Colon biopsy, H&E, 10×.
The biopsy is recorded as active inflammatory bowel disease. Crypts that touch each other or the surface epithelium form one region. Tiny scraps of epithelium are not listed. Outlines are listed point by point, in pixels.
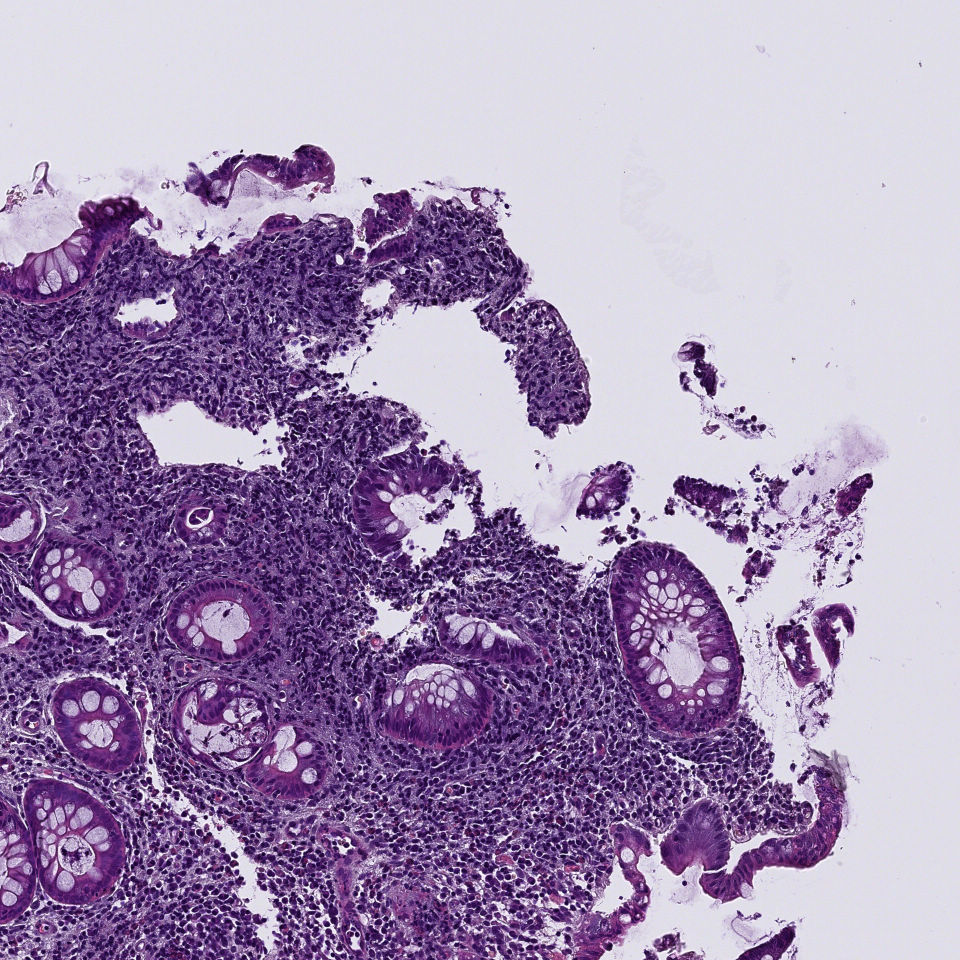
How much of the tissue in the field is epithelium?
About 25%.
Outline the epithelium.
153,213 127,197 88,202 78,228 60,245 32,253 20,265 0,266 0,294 41,303 75,293 90,280 112,239 137,221 153,223
336,167 334,161 322,149 306,145 290,158 267,154 250,157 238,155 226,159 208,174 196,167 184,183 184,188 205,205 227,205 238,177 243,172 253,172 291,190 332,178
302,222 294,215 280,213 268,218 260,227 260,231 265,234 285,232 300,227
409,193 378,193 373,197 376,207 368,207 363,212 361,226 365,231 365,241 373,248 367,255 369,263 410,256 415,251 417,241 412,234 392,236 404,228 415,214 415,204
686,344 681,350 682,356 693,365 693,374 702,388 709,393 714,392 718,381 715,370 705,360 704,349 696,342
0,496 0,551 17,553 34,543 44,520 36,505
213,500 195,497 177,514 175,528 186,544 204,546 223,535 228,518 224,509
415,450 376,463 360,477 353,490 355,521 374,555 401,569 412,563 404,552 408,529 393,505 408,495 432,497 448,485 452,475 446,463
622,462 592,473 592,479 577,508 580,515 599,520 625,504 632,479
674,484 673,491 689,504 705,510 704,516 708,527 718,534 726,532 731,538 746,539 747,529 744,526 733,526 729,523 730,516 741,512 740,506 735,503 728,510 722,509 725,501 737,496 735,490 689,476 683,476
869,475 859,478 848,490 843,491 838,495 838,510 843,516 846,516 857,508 863,494 871,486 872,479
47,533 31,569 32,588 39,599 73,622 88,623 109,615 125,591 113,557 82,538 59,530
173,602 166,618 170,636 185,653 205,660 247,658 265,644 275,622 266,598 234,579 202,580; excluding 213,605 238,606 246,616 247,628 240,637 233,641 230,647 221,639 213,636 206,628 206,611
440,618 440,640 454,654 504,666 528,666 535,660 530,647 497,632 486,618 469,609 452,608
640,542 621,557 611,584 626,674 660,725 686,736 710,731 734,714 744,660 732,623 684,554; excluding 686,630 695,636 702,658 703,671 691,685 677,684 666,665 665,641 672,641 675,632
760,551 756,551 750,557 744,567 743,574 748,584 752,583 754,576 761,578 765,577 773,566 772,561 762,560 762,554
791,619 776,629 775,638 787,670 799,685 804,686 813,681 818,672 808,641 809,632 803,624
842,604 833,604 821,609 815,615 813,621 815,635 833,668 836,668 841,661 840,633 842,631 850,633 855,625 852,614
66,683 54,697 52,713 69,752 100,770 115,772 131,764 143,736 124,697 93,678
176,701 172,734 190,757 221,772 243,768 256,789 276,799 301,799 324,784 330,763 323,744 291,717 273,720 247,684 199,680; excluding 186,721 189,720 196,724 210,727 228,725 244,740 233,750 212,751 208,753 192,745 191,733 186,726
377,678 369,696 371,716 395,738 444,749 470,740 489,717 487,687 451,662 395,664
843,778 827,760 822,766 810,767 797,782 803,784 810,774 816,775 819,817 813,827 796,836 765,841 746,852 730,872 726,868 731,855 730,836 720,809 708,801 697,803 683,816 661,845 662,861 673,872 700,867 703,872 699,881 705,893 726,902 742,897 753,885 757,872 765,867 812,867 828,856 842,829 847,803
101,803 72,785 41,779 26,793 24,822 0,788 0,924 29,906 38,883 54,899 72,905 91,903 107,892 121,873 126,850 118,824
635,828 619,825 613,832 615,855 633,895 612,914 596,914 579,928 574,936 576,954 573,959 600,959 630,928 645,921 651,890 638,865 650,858 653,850 648,838
653,944 659,952 665,950 669,951 669,955 666,959 703,959 693,951 686,952 680,956 674,956 672,954 674,949 677,948 679,951 684,944 680,941 679,933 666,934 661,939 656,939
795,934 791,929 785,929 767,942 748,950 737,959 781,959 792,945